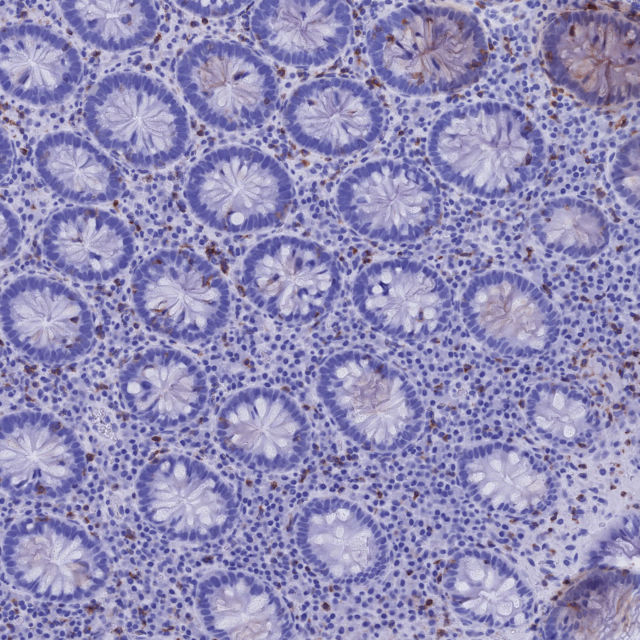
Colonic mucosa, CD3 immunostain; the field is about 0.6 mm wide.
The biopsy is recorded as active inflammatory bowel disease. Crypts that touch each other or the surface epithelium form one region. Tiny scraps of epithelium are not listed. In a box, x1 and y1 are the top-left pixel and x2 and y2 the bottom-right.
Epithelium:
x1=0 y1=127 x2=13 y2=180
x1=0 y1=24 x2=82 y2=106
x1=62 y1=0 x2=158 y2=52
x1=84 y1=72 x2=189 y2=168
x1=176 y1=40 x2=280 y2=132
x1=176 y1=0 x2=250 y2=17
x1=252 y1=0 x2=352 y2=67
x1=283 y1=78 x2=384 y2=157
x1=367 y1=3 x2=490 y2=96
x1=428 y1=102 x2=545 y2=199
x1=543 y1=11 x2=639 y2=107
x1=0 y1=203 x2=22 y2=261
x1=35 y1=132 x2=135 y2=283
x1=132 y1=250 x2=231 y2=343
x1=186 y1=146 x2=295 y2=233
x1=242 y1=235 x2=341 y2=324
x1=337 y1=160 x2=442 y2=242
x1=531 y1=197 x2=611 y2=258
x1=611 y1=135 x2=639 y2=212
x1=0 y1=277 x2=93 y2=364
x1=119 y1=348 x2=208 y2=428
x1=317 y1=351 x2=426 y2=453
x1=353 y1=259 x2=453 y2=342
x1=461 y1=269 x2=561 y2=358
x1=525 y1=382 x2=603 y2=450
x1=0 y1=410 x2=87 y2=499
x1=136 y1=455 x2=239 y2=543
x1=216 y1=388 x2=310 y2=471
x1=290 y1=496 x2=392 y2=587
x1=458 y1=442 x2=561 y2=517
x1=543 y1=494 x2=639 y2=639
x1=3 y1=517 x2=110 y2=603
x1=197 y1=571 x2=294 y2=639
x1=444 y1=548 x2=537 y2=633
Epithelium makes up about 50% of the tissue, in 34 regions, 12 cut by the border.